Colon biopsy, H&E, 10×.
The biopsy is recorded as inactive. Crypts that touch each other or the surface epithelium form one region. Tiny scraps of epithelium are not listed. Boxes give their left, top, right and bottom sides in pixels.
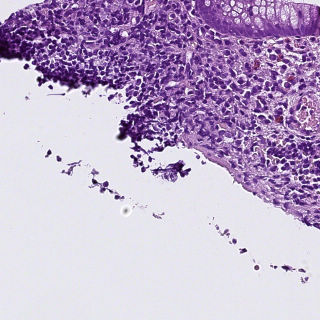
Epithelium makes up about 10% of the tissue, in 1 region, 1 cut by the border.
Epithelium:
left=196, top=0, right=319, bottom=40